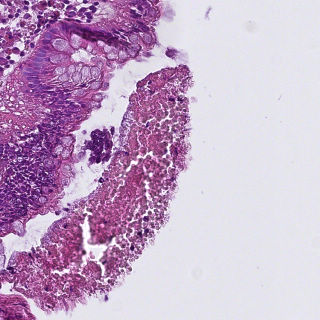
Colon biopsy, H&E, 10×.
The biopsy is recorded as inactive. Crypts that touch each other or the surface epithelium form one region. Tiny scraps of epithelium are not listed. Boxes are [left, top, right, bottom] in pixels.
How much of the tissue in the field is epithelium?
About 35%.
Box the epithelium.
[0, 0, 164, 242]